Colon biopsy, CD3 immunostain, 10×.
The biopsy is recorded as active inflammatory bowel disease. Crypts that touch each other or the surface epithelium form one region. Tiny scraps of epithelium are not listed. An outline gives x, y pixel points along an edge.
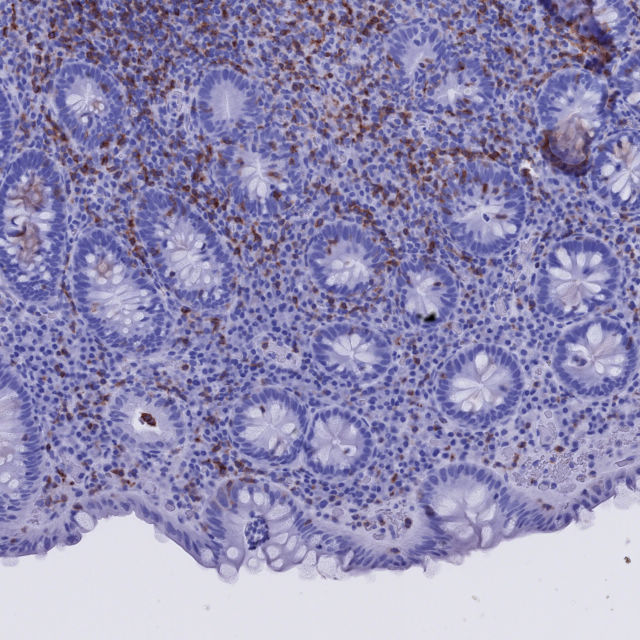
Epithelium makes up about 40% of the tissue, in 19 regions, 6 cut by the border.
Epithelium:
(0, 86) (0, 175) (10, 173) (0, 190) (0, 271) (18, 297) (43, 304) (56, 294) (66, 198) (59, 169) (46, 155) (31, 151) (8, 163) (13, 114)
(66, 65) (55, 85) (58, 115) (77, 142) (88, 149) (107, 148) (125, 125) (121, 92) (108, 74) (94, 67)
(214, 70) (200, 85) (197, 114) (219, 143) (217, 176) (240, 208) (271, 217) (298, 204) (306, 193) (299, 154) (268, 126) (257, 83) (234, 70)
(391, 35) (381, 70) (392, 90) (420, 81) (428, 107) (453, 120) (481, 115) (492, 106) (496, 81) (489, 68) (462, 54) (438, 28) (419, 19)
(554, 77) (538, 101) (544, 148) (554, 167) (573, 178) (588, 174) (594, 192) (622, 211) (638, 211) (639, 132) (620, 131) (593, 157) (591, 149) (609, 124) (608, 92) (585, 73)
(540, 0) (558, 25) (595, 46) (608, 47) (628, 32) (632, 12) (624, 0)
(639, 50) (620, 67) (615, 77) (616, 85) (628, 106) (639, 116)
(91, 231) (79, 241) (73, 258) (80, 313) (113, 348) (136, 357) (155, 356) (171, 333) (172, 316) (120, 242) (107, 231)
(149, 191) (137, 205) (136, 223) (163, 283) (197, 309) (225, 308) (235, 294) (237, 271) (216, 232) (177, 197)
(311, 241) (308, 263) (319, 286) (328, 293) (353, 297) (385, 288) (391, 258) (368, 232) (336, 223)
(462, 161) (449, 171) (441, 188) (441, 219) (462, 248) (478, 255) (501, 253) (523, 230) (525, 192) (507, 171) (481, 159)
(601, 241) (575, 239) (550, 250) (537, 282) (537, 300) (547, 314) (571, 320) (606, 306) (614, 298) (621, 265)
(0, 351) (0, 561) (73, 546) (101, 520) (133, 514) (151, 525) (159, 539) (171, 541) (228, 580) (242, 568) (319, 571) (327, 561) (332, 562) (332, 576) (398, 573) (448, 563) (512, 539) (560, 532) (589, 521) (597, 507) (639, 494) (639, 465) (602, 476) (568, 501) (551, 503) (487, 468) (453, 463) (432, 472) (419, 487) (418, 524) (398, 546) (325, 524) (285, 491) (249, 477) (222, 485) (208, 499) (196, 529) (137, 496) (118, 493) (82, 500) (61, 522) (35, 528) (26, 519) (43, 487) (45, 446) (33, 398)
(314, 336) (312, 350) (316, 361) (324, 370) (347, 383) (374, 383) (391, 362) (387, 339) (365, 326) (335, 324) (321, 329)
(402, 262) (392, 290) (395, 308) (408, 325) (417, 327) (445, 322) (457, 307) (459, 298) (451, 273) (427, 257)
(495, 345) (482, 343) (446, 363) (437, 379) (436, 396) (442, 410) (472, 428) (486, 428) (512, 414) (524, 389) (525, 377) (515, 356)
(602, 317) (576, 326) (560, 339) (555, 350) (556, 375) (585, 398) (604, 398) (620, 391) (639, 366) (634, 339) (625, 328)
(118, 394) (110, 406) (109, 421) (121, 442) (152, 452) (173, 451) (182, 446) (187, 421) (175, 400) (143, 387) (131, 387)
(233, 413) (231, 430) (238, 447) (257, 462) (290, 465) (302, 461) (321, 476) (347, 478) (372, 454) (372, 436) (355, 415) (333, 408) (310, 416) (300, 402) (281, 390) (268, 388) (245, 395)